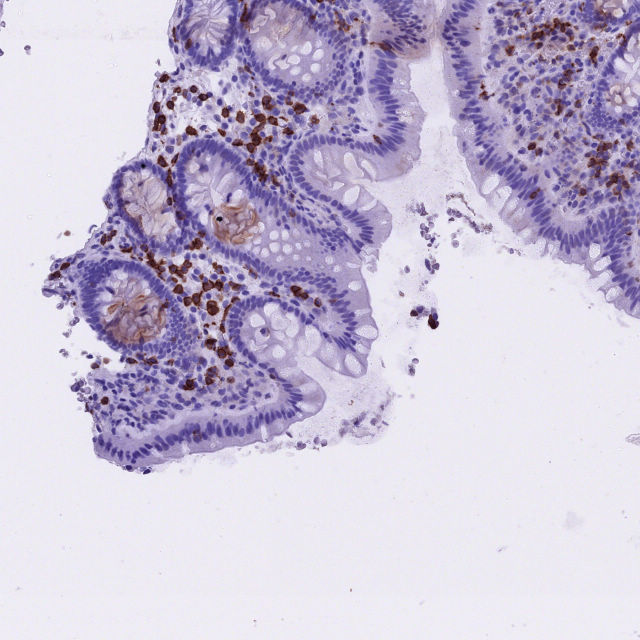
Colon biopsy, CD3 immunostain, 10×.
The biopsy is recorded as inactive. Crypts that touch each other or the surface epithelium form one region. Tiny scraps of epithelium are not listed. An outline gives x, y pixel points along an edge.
Epithelium:
514,0 446,0 441,10 434,0 365,0 373,20 368,134 315,134 299,142 288,159 296,184 335,210 346,229 300,213 257,184 236,152 211,139 183,148 173,183 146,159 116,172 110,187 116,210 141,246 170,257 197,238 266,279 311,288 327,305 328,316 322,324 275,296 236,300 226,313 226,333 238,352 276,384 276,398 242,413 192,416 145,438 101,431 91,439 98,457 128,471 146,471 188,455 269,443 318,414 326,402 324,388 304,369 306,362 315,360 354,380 367,373 379,327 362,268 369,255 380,255 393,229 389,209 368,185 404,177 420,157 426,113 411,87 410,66 426,58 434,44 457,147 478,194 526,245 582,266 592,280 606,273 598,290 616,309 639,320 639,270 633,256 639,209 617,205 566,216 540,174 507,145 506,127 485,84 481,35 489,6
184,0 177,30 200,67 220,66 240,40 265,84 311,106 323,105 348,74 350,39 299,0 252,0 244,10 239,0
579,10 580,19 585,25 603,30 639,14 639,0 584,0
639,23 622,37 594,87 586,119 595,129 616,132 639,116
84,267 78,283 81,311 109,347 161,357 196,353 200,332 151,271 123,259
Epithelium makes up about 55% of the tissue, in 5 regions, 4 cut by the border.